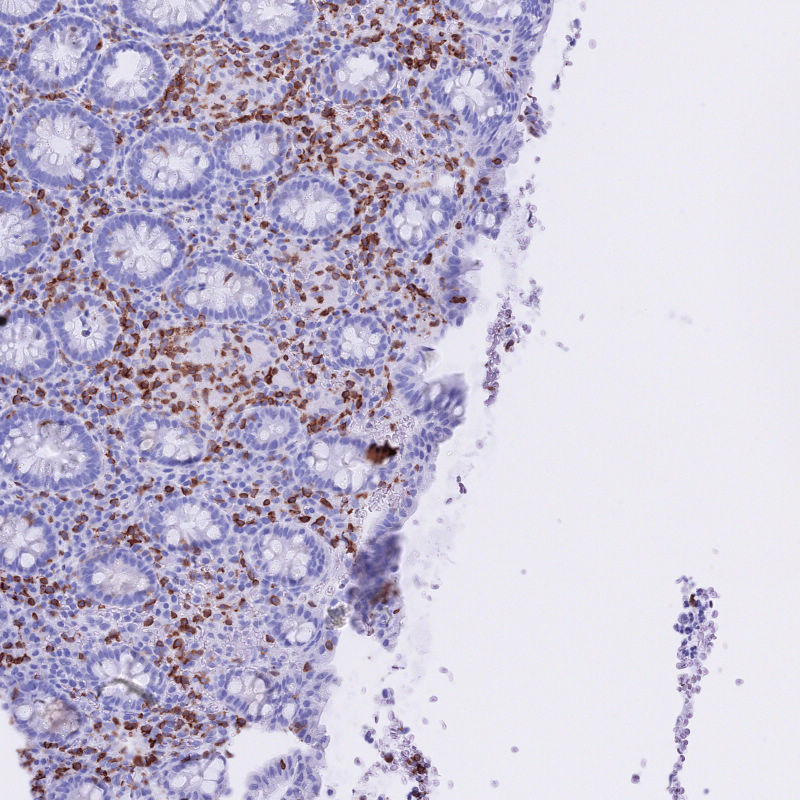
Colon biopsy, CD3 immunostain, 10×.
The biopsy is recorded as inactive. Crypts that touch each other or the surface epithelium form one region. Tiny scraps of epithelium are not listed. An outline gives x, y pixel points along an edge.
Epithelium:
57,0 0,0 0,69 15,49 13,35 6,25 31,24 52,12
27,111 17,123 12,144 31,178 51,188 74,189 102,174 115,151 108,126 67,104
19,58 19,71 34,87 61,91 86,78 92,99 113,111 134,111 149,104 167,81 162,58 143,43 122,43 97,60 99,34 92,23 78,16 47,24 25,43; excluding 139,53 141,56 139,70 137,72 139,78 132,82 121,80 115,86 110,87 108,84 108,78 110,72 118,65 116,58 117,54 120,51 124,52 128,50
120,6 129,23 139,29 160,36 178,36 197,31 208,24 220,11 225,0 187,0 184,20 178,19 178,8 171,7 164,12 163,0 120,0
289,140 270,122 231,129 213,144 184,128 168,128 136,147 128,176 153,198 183,201 209,185 217,169 237,179 266,176 284,162
227,21 243,40 276,44 303,33 316,8 312,0 231,0; excluding 257,13 258,5 262,1 266,3 272,2 273,6 276,8 282,7 284,4 292,7 291,12 286,16 276,15 273,18 267,20 262,20 260,15
397,68 384,54 358,47 343,51 327,66 322,85 327,96 339,104 369,105 396,81; excluding 378,64 374,73 366,75 358,84 355,85 349,82 351,70 348,66 348,62 352,58 358,58 360,55 366,54 371,60
555,0 484,0 476,11 472,5 479,0 444,0 476,26 511,33 509,67 503,77 483,64 459,62 439,70 429,80 428,97 468,133 477,159 477,177 470,181 468,190 457,192 429,185 407,189 385,221 385,236 398,250 410,252 422,249 454,225 461,229 443,261 438,281 445,313 455,323 463,321 477,299 466,275 478,271 481,262 467,256 466,251 478,243 480,235 496,239 511,212 504,190 505,170 524,144 516,123 521,121 520,108 535,78 531,63 542,48; excluding 477,70 480,70 484,77 482,83 478,87 484,99 484,103 481,106 466,95 463,91 466,86 470,85 470,81 474,72
0,194 0,273 30,263 39,255 48,238 48,220 25,198
110,219 96,234 94,254 114,281 152,289 178,268 185,256 185,241 172,222 144,213
169,288 179,308 200,323 254,322 272,308 272,289 253,269 223,255 205,254 194,260
273,199 270,215 284,231 295,236 328,237 339,232 352,218 352,204 346,190 331,179 293,179
114,312 91,294 62,296 48,318 25,308 3,309 0,298 0,376 29,380 44,374 57,355 56,337 74,360 102,362 119,331
427,345 417,347 407,356 393,377 394,392 419,421 402,451 386,441 366,436 328,433 311,440 295,461 302,483 339,497 365,497 383,488 399,465 404,487 390,499 372,526 364,549 335,592 325,617 302,603 282,603 269,616 272,633 285,648 299,654 303,661 300,667 285,676 232,669 215,681 217,696 229,710 269,732 291,732 309,746 306,752 297,749 248,778 243,799 269,799 280,785 286,784 278,799 318,796 319,770 330,742 327,730 319,722 331,695 329,687 340,683 327,667 339,641 338,629 348,618 353,631 374,636 391,652 404,627 397,567 404,541 400,530 417,509 420,494 434,480 439,445 464,422 468,391 461,372 424,380 423,374 434,359 434,350
356,315 346,318 332,330 328,346 340,365 365,369 383,357 388,347 388,336 374,319
1,507 0,566 25,574 46,567 57,554 57,537 50,524 23,507
4,415 0,424 0,469 15,481 60,491 89,486 99,478 99,448 72,416 41,405
129,414 125,434 142,456 167,467 189,467 202,459 205,435 196,423 186,423 162,411 136,410
147,516 153,541 175,553 197,555 229,542 225,517 199,497 164,497
240,423 244,440 251,448 261,452 282,449 301,435 296,417 280,408 262,408
81,566 80,578 87,592 109,606 131,607 144,601 156,587 152,568 123,549 93,553
253,540 256,567 266,579 283,587 300,589 312,584 330,565 325,547 301,527 274,525 261,530
18,685 10,695 8,710 20,733 31,740 58,745 79,734 85,723 83,713 53,685 41,679
87,655 83,665 87,686 103,704 123,712 141,712 156,704 164,689 163,676 141,652 122,646
226,758 213,750 185,755 165,773 163,787 173,799 230,796
48,793 49,799 114,799 112,792 101,780 81,774 67,775 56,782
Epithelium makes up about 40% of the tissue, in 26 regions, 11 cut by the border.